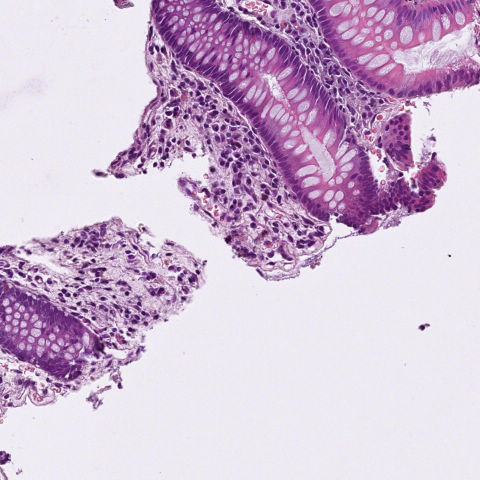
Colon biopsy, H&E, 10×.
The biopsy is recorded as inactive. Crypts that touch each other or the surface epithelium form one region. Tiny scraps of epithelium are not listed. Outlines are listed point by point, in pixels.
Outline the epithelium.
152,1 151,17 175,58 215,83 250,122 308,213 359,236 389,228 391,212 411,215 433,205 447,177 443,164 433,159 410,180 379,184 347,116 283,38 216,0
307,0 341,63 378,92 404,101 479,83 479,63 470,57 408,71 395,57 479,19 479,0
404,113 393,117 383,128 384,149 391,160 402,170 409,168 413,161 411,120
0,280 0,346 57,379 72,381 104,350 102,339 78,319 33,292
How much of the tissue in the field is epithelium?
About 40%.